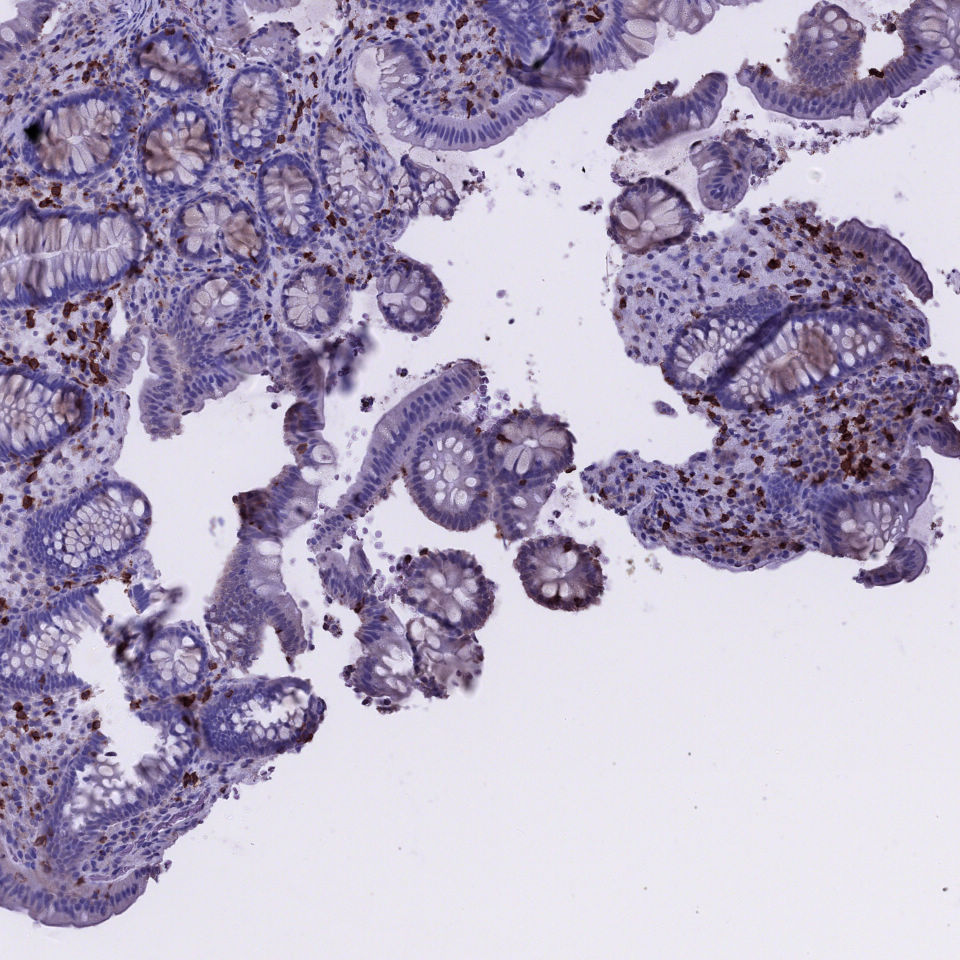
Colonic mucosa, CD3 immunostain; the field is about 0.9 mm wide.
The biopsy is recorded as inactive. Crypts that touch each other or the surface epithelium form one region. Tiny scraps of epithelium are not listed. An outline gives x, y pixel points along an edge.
Epithelium:
(64, 0) (14, 0) (15, 17) (0, 26) (0, 73) (36, 41)
(134, 98) (113, 88) (96, 88) (45, 106) (23, 133) (24, 161) (43, 177) (62, 183) (105, 173) (117, 163) (137, 120)
(132, 53) (134, 72) (143, 85) (157, 94) (186, 95) (211, 86) (211, 70) (194, 41) (180, 30) (155, 34)
(198, 105) (167, 105) (141, 131) (137, 161) (140, 179) (150, 191) (179, 195) (210, 181) (218, 158) (211, 118)
(222, 32) (230, 42) (248, 49) (262, 40) (253, 27) (257, 16) (288, 12) (300, 6) (302, 0) (224, 0)
(272, 67) (244, 67) (225, 89) (225, 137) (233, 153) (244, 159) (258, 158) (273, 147) (287, 115) (286, 84)
(325, 114) (318, 124) (315, 153) (326, 197) (344, 218) (362, 220) (381, 208) (380, 173) (352, 130)
(387, 129) (397, 141) (436, 154) (486, 150) (550, 112) (589, 76) (627, 70) (645, 59) (662, 25) (696, 34) (722, 7) (763, 0) (611, 0) (605, 27) (572, 44) (549, 41) (546, 0) (475, 0) (508, 35) (520, 92) (473, 119) (424, 115) (412, 103) (423, 89) (424, 59) (413, 44) (391, 39) (374, 55)
(728, 76) (714, 71) (689, 93) (652, 106) (639, 118) (623, 119) (614, 129) (617, 140) (631, 148) (653, 149) (704, 131) (722, 108) (729, 91)
(959, 0) (914, 2) (900, 21) (902, 54) (866, 77) (857, 74) (865, 31) (836, 4) (816, 6) (798, 23) (787, 53) (788, 80) (763, 64) (745, 64) (736, 77) (774, 113) (813, 120) (864, 118) (937, 69) (959, 68)
(0, 219) (0, 309) (46, 308) (130, 281) (142, 263) (141, 226) (120, 209) (24, 207)
(171, 224) (171, 243) (185, 259) (204, 262) (229, 256) (239, 263) (264, 267) (269, 262) (266, 237) (253, 210) (245, 202) (219, 193) (207, 193) (185, 202)
(286, 153) (261, 166) (256, 175) (256, 198) (274, 239) (290, 249) (299, 249) (317, 237) (326, 214) (310, 168)
(403, 155) (386, 198) (388, 210) (399, 219) (449, 218) (459, 204) (454, 182) (422, 160)
(660, 178) (630, 184) (611, 204) (609, 234) (633, 254) (682, 242) (694, 229) (698, 216) (686, 196)
(743, 132) (727, 131) (716, 140) (697, 140) (689, 148) (699, 197) (708, 210) (730, 211) (739, 204) (747, 191) (749, 175) (764, 161) (764, 153)
(828, 229) (828, 235) (848, 250) (885, 265) (920, 302) (926, 304) (934, 299) (933, 284) (921, 263) (903, 243) (886, 231) (869, 227) (855, 219)
(0, 367) (0, 460) (41, 455) (87, 429) (93, 399) (82, 386) (26, 366)
(234, 274) (200, 279) (185, 291) (163, 328) (135, 325) (114, 347) (105, 375) (111, 390) (128, 385) (147, 362) (149, 376) (138, 406) (144, 429) (154, 440) (180, 431) (185, 416) (228, 395) (269, 362) (264, 345) (239, 346) (229, 340) (251, 319) (250, 292)
(275, 326) (271, 343) (283, 358) (295, 398) (283, 426) (294, 462) (239, 505) (238, 544) (209, 599) (206, 633) (184, 626) (147, 629) (135, 667) (147, 687) (162, 697) (187, 695) (201, 684) (211, 666) (210, 643) (231, 662) (247, 668) (259, 655) (268, 628) (290, 661) (312, 642) (284, 581) (282, 550) (317, 512) (323, 488) (317, 474) (335, 465) (337, 453) (323, 434) (328, 391) (324, 358)
(327, 265) (300, 269) (280, 292) (283, 320) (307, 336) (329, 333) (342, 323) (347, 310) (343, 281)
(472, 359) (419, 386) (377, 421) (355, 482) (309, 540) (324, 589) (360, 621) (355, 683) (372, 697) (408, 698) (443, 656) (458, 651) (457, 637) (481, 628) (494, 608) (491, 584) (475, 559) (443, 551) (408, 567) (400, 593) (413, 616) (403, 622) (375, 592) (361, 547) (352, 546) (347, 556) (339, 552) (401, 473) (422, 513) (447, 530) (473, 531) (492, 512) (501, 537) (521, 543) (516, 567) (538, 603) (581, 609) (603, 589) (601, 568) (582, 545) (562, 535) (531, 539) (554, 480) (574, 458) (575, 439) (557, 418) (533, 409) (508, 414) (484, 437) (467, 418) (450, 415) (483, 378)
(384, 265) (377, 270) (375, 283) (378, 309) (392, 327) (402, 332) (421, 334) (428, 330) (443, 307) (443, 288) (438, 278) (413, 259)
(662, 371) (679, 392) (735, 413) (759, 411) (875, 366) (893, 352) (895, 335) (871, 314) (798, 305) (761, 289) (680, 326)
(148, 498) (125, 480) (102, 480) (29, 517) (21, 545) (31, 562) (61, 577) (103, 572) (133, 554) (148, 536)
(948, 411) (907, 428) (907, 456) (889, 485) (867, 491) (832, 488) (816, 501) (825, 542) (835, 556) (878, 560) (891, 545) (882, 565) (861, 573) (867, 584) (910, 583) (924, 568) (925, 548) (914, 523) (932, 487) (933, 466) (922, 452) (928, 448) (945, 457) (959, 456) (959, 429)
(98, 586) (87, 585) (27, 614) (0, 637) (1, 690) (17, 697) (69, 692) (82, 684) (70, 668) (71, 649) (88, 627) (95, 630) (104, 622)
(132, 587) (133, 599) (139, 613) (141, 613) (155, 602) (159, 601) (164, 595) (159, 591) (160, 588) (155, 584) (153, 584) (151, 588) (147, 590) (144, 589) (142, 584) (136, 584)
(323, 704) (308, 683) (293, 677) (236, 685) (200, 706) (157, 703) (137, 715) (161, 742) (134, 768) (135, 781) (111, 760) (117, 754) (110, 737) (95, 731) (69, 764) (38, 841) (44, 874) (21, 871) (0, 839) (0, 907) (54, 927) (93, 927) (126, 911) (145, 893) (155, 868) (112, 883) (65, 885) (86, 856) (105, 853) (105, 829) (165, 799) (200, 749) (225, 760) (296, 749) (316, 732)
Epithelium makes up about 50% of the tissue, in 29 regions, 9 cut by the border.